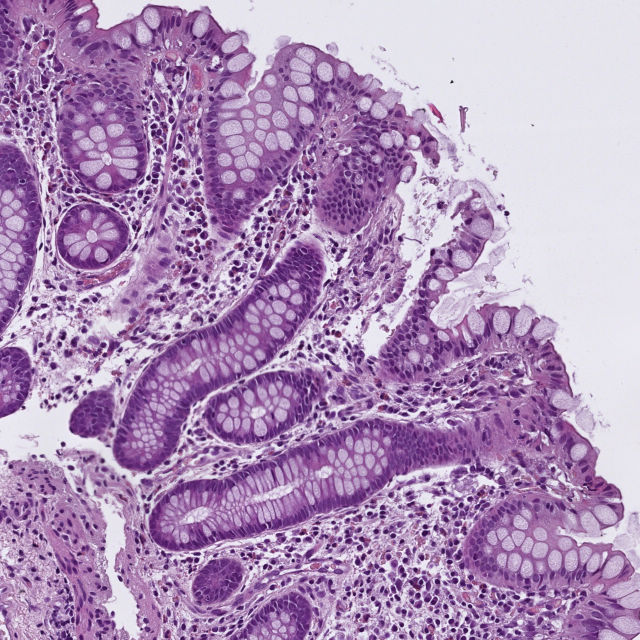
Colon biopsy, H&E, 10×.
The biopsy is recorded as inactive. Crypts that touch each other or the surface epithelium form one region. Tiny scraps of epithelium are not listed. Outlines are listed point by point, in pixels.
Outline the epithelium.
0,0 0,71 21,46 26,16 52,25 60,51 85,68 59,116 58,143 66,163 98,193 124,192 145,175 141,85 151,60 181,53 203,68 200,141 219,252 327,120 343,128 343,153 313,203 319,222 342,236 363,228 379,202 413,178 414,152 440,162 435,138 399,94 311,44 285,45 257,78 244,36 205,10 148,3 104,28 93,0
10,144 0,145 0,337 33,275 43,223 34,169
86,203 66,214 56,234 56,246 62,257 74,267 97,270 120,256 126,249 130,232 125,221 112,209 97,203
317,243 298,241 222,319 188,333 153,360 131,393 113,443 121,466 145,473 162,465 200,400 259,371 295,339 327,270
149,518 149,533 159,546 195,551 357,506 396,476 493,460 516,448 538,448 584,492 584,499 543,492 509,497 470,532 464,543 465,564 501,587 586,589 586,603 570,613 559,639 639,635 639,604 626,603 628,595 619,590 635,575 628,558 604,542 576,539 588,533 586,518 602,532 617,526 625,512 618,488 597,473 597,450 567,418 574,393 553,344 555,332 540,334 539,318 520,322 520,309 497,303 472,308 447,326 433,319 448,284 474,267 495,231 494,218 477,191 455,206 459,229 423,274 416,299 374,360 375,371 386,382 413,384 477,354 512,349 530,368 527,401 452,428 424,428 380,417 359,420 224,478 181,482 159,500
19,347 0,349 0,419 20,409 33,388 31,361
326,378 315,368 261,374 215,396 204,417 221,439 256,446 301,424 328,391
106,388 92,391 76,407 70,419 72,432 87,439 101,436 114,417 115,400
241,563 230,558 220,558 207,564 198,573 192,585 194,598 203,605 227,601 242,583 244,568
312,605 298,592 287,591 273,598 228,639 305,639 314,615
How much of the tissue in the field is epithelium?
About 45%.